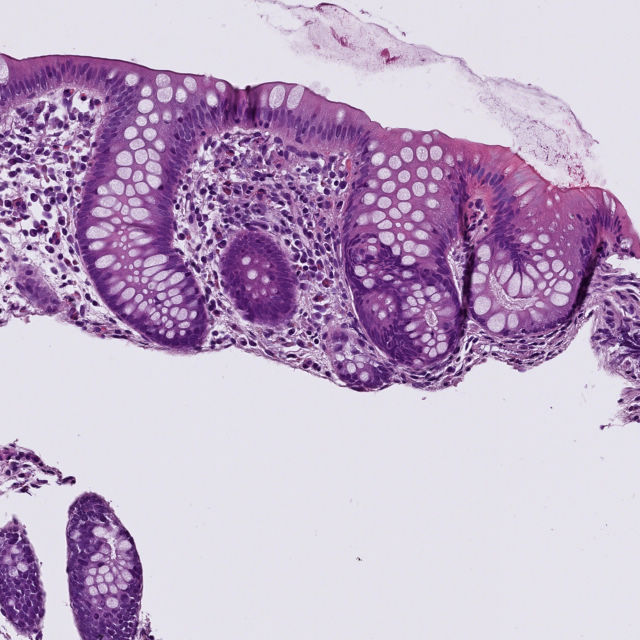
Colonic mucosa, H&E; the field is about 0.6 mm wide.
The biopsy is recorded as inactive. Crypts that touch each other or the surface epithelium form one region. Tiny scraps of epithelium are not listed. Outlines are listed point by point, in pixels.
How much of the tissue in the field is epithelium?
About 55%.
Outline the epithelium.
(0, 53) (0, 124) (63, 87) (100, 97) (75, 221) (79, 254) (110, 310) (174, 351) (194, 350) (209, 331) (200, 287) (174, 245) (174, 203) (200, 146) (231, 129) (268, 131) (351, 161) (342, 260) (368, 338) (331, 327) (326, 355) (337, 377) (363, 392) (388, 383) (398, 367) (429, 369) (455, 354) (469, 320) (502, 339) (569, 324) (608, 246) (639, 257) (639, 236) (614, 195) (554, 185) (500, 145) (385, 128) (295, 83) (241, 89) (120, 59)
(249, 231) (240, 234) (220, 260) (223, 287) (244, 318) (274, 327) (293, 316) (297, 278) (273, 238)
(19, 262) (15, 274) (16, 295) (43, 314) (51, 317) (61, 313) (64, 308) (62, 302) (38, 268) (30, 263)
(86, 494) (70, 509) (74, 620) (82, 639) (135, 639) (144, 576) (134, 538) (101, 497)
(9, 525) (0, 530) (0, 606) (15, 631) (26, 635) (43, 617) (46, 595) (31, 545)